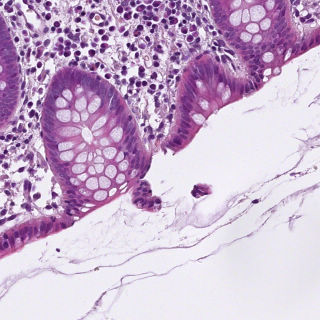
Colon biopsy, H&E, 10×.
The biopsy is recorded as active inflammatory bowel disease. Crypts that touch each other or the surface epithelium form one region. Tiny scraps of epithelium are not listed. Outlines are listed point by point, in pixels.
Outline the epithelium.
99,76 65,68 53,78 41,124 61,198 51,214 34,216 0,233 0,260 73,226 127,193 139,208 153,207 157,198 145,176 154,154 119,92
0,11 0,130 10,122 19,104 20,82 22,75 19,66 19,59 11,38 9,28 3,14
319,25 298,26 287,0 208,0 211,15 236,52 242,69 234,73 207,57 194,60 184,70 178,110 160,145 162,152 170,150 175,155 184,149 212,114 257,92 278,76 283,66 319,46
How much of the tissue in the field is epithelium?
About 45%.